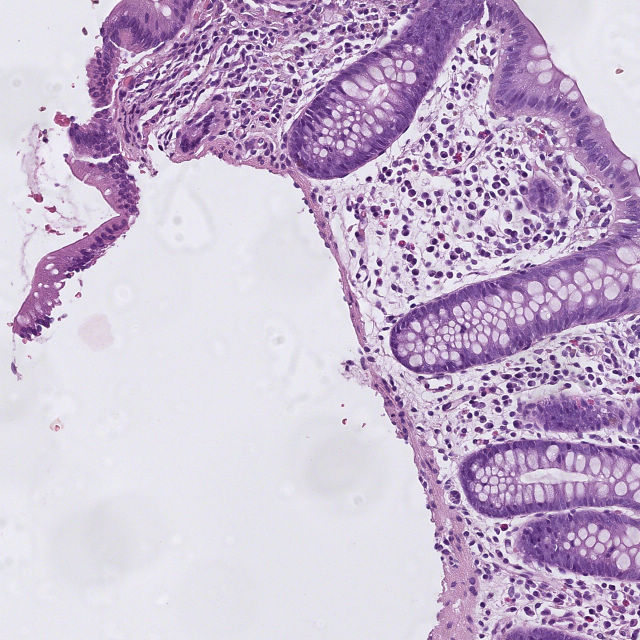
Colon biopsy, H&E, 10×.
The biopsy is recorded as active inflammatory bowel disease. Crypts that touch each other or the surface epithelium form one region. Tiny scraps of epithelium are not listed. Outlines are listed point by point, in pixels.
Epithelium:
200,0 123,0 103,24 102,44 86,67 88,94 95,111 86,124 71,123 67,129 72,147 65,162 78,179 100,192 115,215 83,238 38,261 31,291 13,322 13,329 20,337 36,337 52,323 51,312 58,304 66,280 93,264 129,228 131,218 138,213 139,189 121,154 113,118 118,69 125,53 136,55 162,50 190,22
293,123 286,143 299,169 317,180 342,179 408,129 470,30 494,32 500,55 492,108 554,122 568,151 610,192 613,223 578,252 414,309 391,330 391,352 406,369 440,377 499,362 573,327 639,315 638,167 513,0 427,0 396,39 345,68
534,178 528,186 528,202 534,208 544,213 554,210 559,205 561,199 559,192 549,180 545,178
460,466 468,502 486,517 556,513 515,533 512,549 527,565 639,583 639,518 615,509 639,514 639,451 520,439 491,444; excluding 521,476 537,470 558,469 569,474 585,475 588,477 588,479 586,481 574,481 564,479 557,481 551,476 547,475 539,478 535,482 524,483 521,481
517,408 522,418 536,422 549,432 579,435 608,430 639,434 639,401 605,401 570,393 553,393
503,638 503,639 589,639 584,638 579,635 572,635 563,631 553,630 546,627 536,627 535,626 521,626 515,628
Epithelium makes up about 40% of the tissue, in 6 regions, 5 cut by the border.